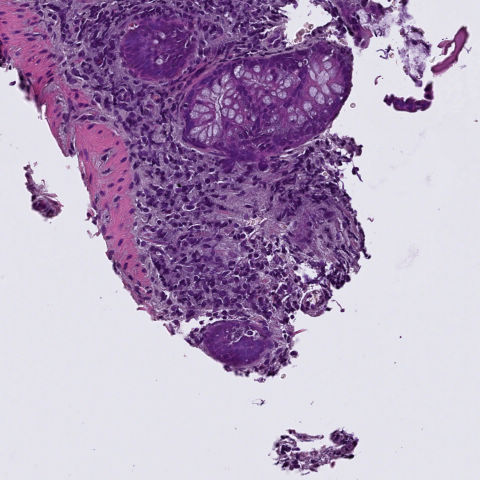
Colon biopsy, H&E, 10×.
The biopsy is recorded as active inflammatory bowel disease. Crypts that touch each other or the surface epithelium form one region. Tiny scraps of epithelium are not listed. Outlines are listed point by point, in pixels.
Epithelium:
(177, 21) (168, 18) (143, 22) (126, 35) (121, 52) (134, 73) (147, 80) (161, 81) (177, 76) (186, 67) (196, 47)
(350, 51) (320, 41) (217, 66) (183, 100) (182, 139) (231, 164) (297, 148) (322, 133) (348, 99)
(349, 0) (343, 5) (342, 13) (356, 43) (365, 47) (372, 36) (373, 26) (384, 11) (380, 5) (367, 0)
(384, 100) (388, 105) (393, 106) (397, 110) (411, 113) (426, 110) (430, 106) (427, 100) (415, 100) (412, 98) (403, 99) (388, 96)
(203, 339) (204, 348) (211, 357) (236, 368) (244, 368) (259, 361) (273, 343) (267, 329) (240, 321) (219, 322) (205, 333)
Epithelium makes up about 20% of the tissue, in 5 regions, 1 cut by the border.